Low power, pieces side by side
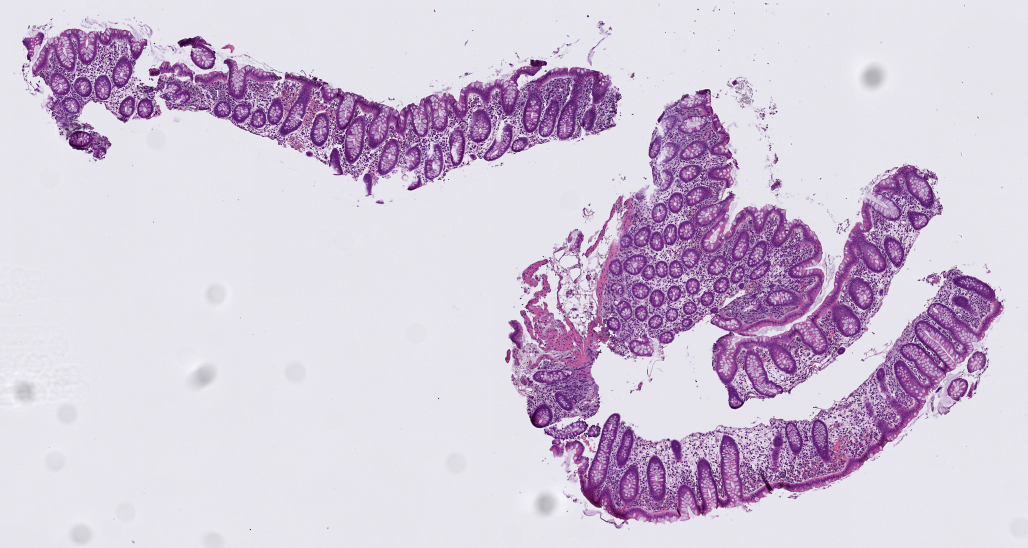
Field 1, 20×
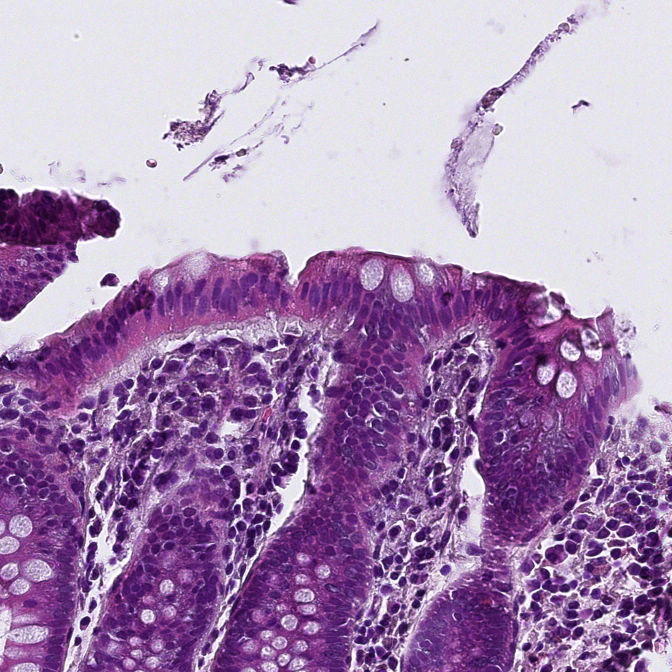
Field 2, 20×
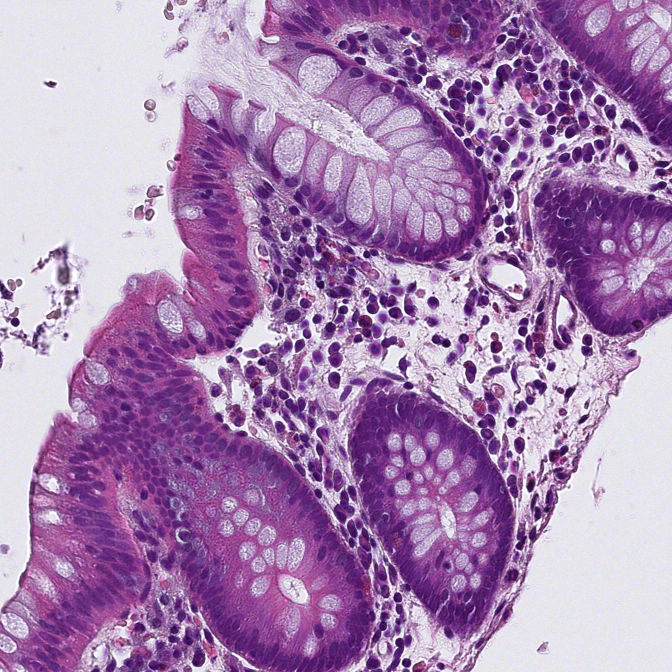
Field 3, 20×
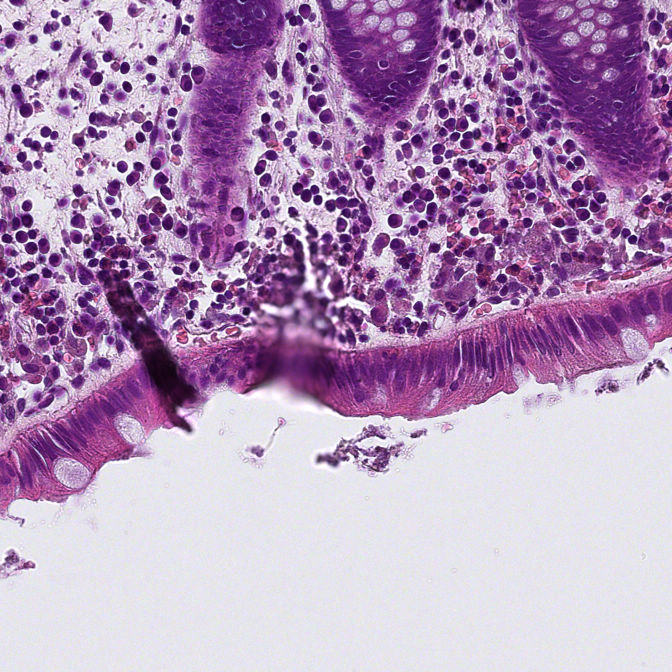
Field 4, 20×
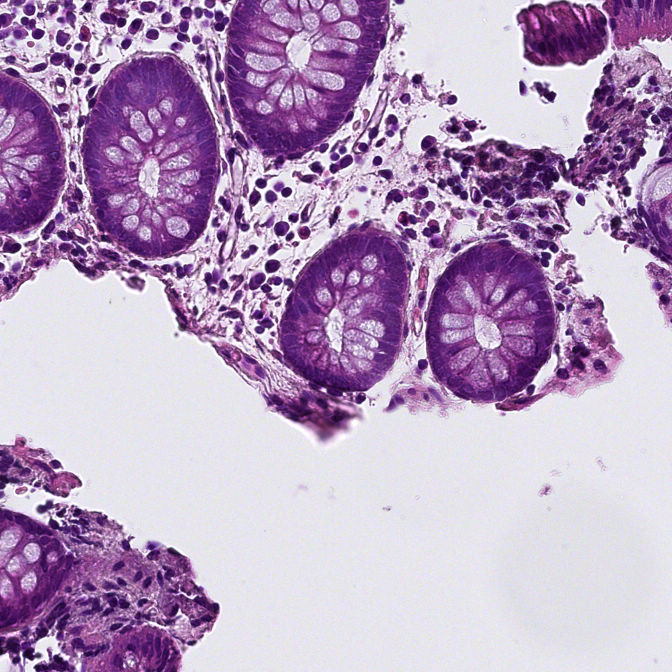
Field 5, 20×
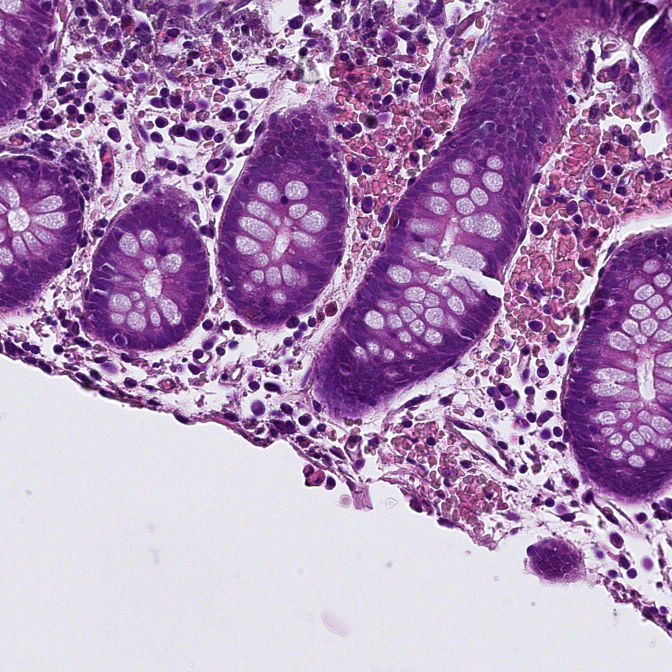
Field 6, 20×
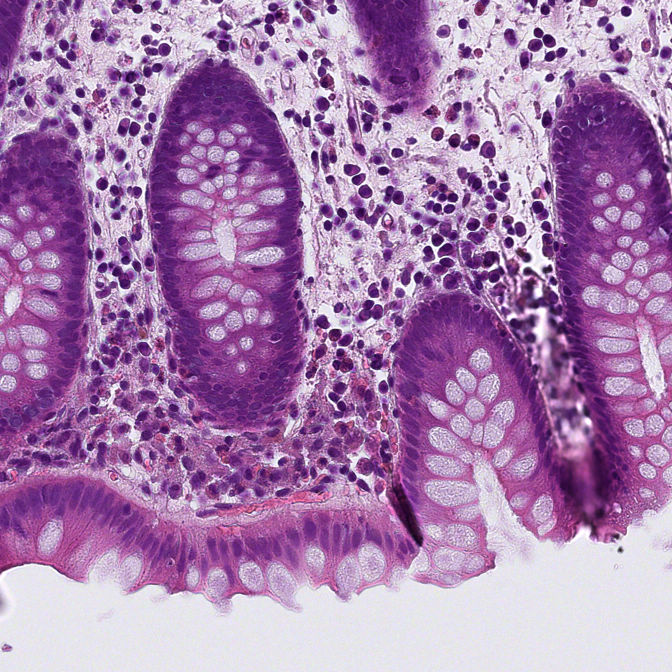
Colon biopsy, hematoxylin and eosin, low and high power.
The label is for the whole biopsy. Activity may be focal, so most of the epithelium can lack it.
Colonic mucosa without active inflammation.